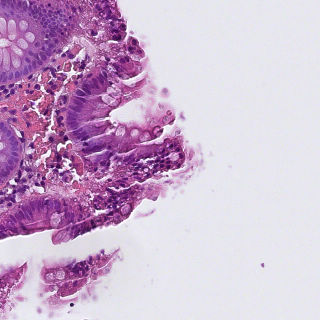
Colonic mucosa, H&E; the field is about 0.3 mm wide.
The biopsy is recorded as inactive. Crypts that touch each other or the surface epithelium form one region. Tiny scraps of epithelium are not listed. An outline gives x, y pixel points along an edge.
Epithelium:
0,118 0,185 5,183 14,174 21,161 23,147 14,129 8,123
0,0 0,85 38,72 81,33 83,23 95,28 95,61 71,91 65,118 92,172 113,177 93,198 25,199 0,215 0,240 49,231 58,245 119,224 142,199 142,183 184,153 180,139 165,134 170,118 152,114 142,123 110,120 125,95 135,94 144,83 139,78 145,67 139,42 127,36 114,0
111,257 102,251 85,260 45,266 41,276 60,297 76,293 88,282 108,274 112,268
25,264 0,274 0,313 5,311 11,292 22,287 24,283 22,277 28,268
Epithelium makes up about 60% of the tissue, in 4 regions, 3 cut by the border.